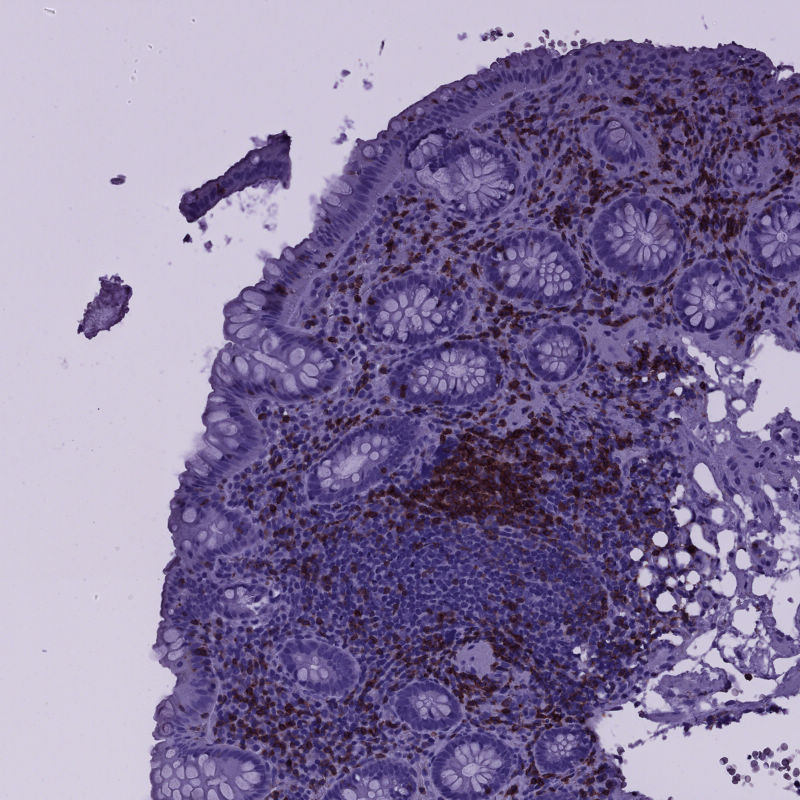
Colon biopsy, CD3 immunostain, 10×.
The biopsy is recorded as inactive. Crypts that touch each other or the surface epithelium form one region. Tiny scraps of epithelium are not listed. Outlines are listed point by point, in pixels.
Epithelium:
(567, 56) (539, 47) (500, 58) (444, 85) (396, 116) (375, 138) (361, 141) (342, 175) (314, 204) (310, 233) (277, 256) (266, 254) (260, 279) (224, 306) (226, 343) (211, 367) (201, 417) (204, 431) (185, 461) (168, 522) (175, 556) (164, 569) (161, 620) (152, 648) (175, 683) (154, 714) (151, 799) (260, 799) (270, 786) (269, 771) (255, 755) (198, 740) (217, 689) (200, 626) (214, 616) (258, 619) (270, 608) (270, 592) (259, 582) (227, 583) (211, 573) (218, 557) (255, 540) (252, 524) (227, 508) (218, 490) (261, 446) (249, 406) (265, 397) (307, 401) (330, 391) (342, 375) (333, 349) (292, 329) (287, 320) (311, 279) (367, 220) (380, 192) (402, 172) (411, 172) (445, 213) (460, 221) (484, 222) (519, 197) (517, 162) (505, 149) (476, 137) (472, 124) (517, 93) (561, 80)
(588, 129) (587, 137) (602, 157) (612, 163) (626, 166) (645, 160) (651, 155) (648, 142) (616, 115) (600, 119)
(289, 135) (283, 132) (273, 133) (263, 147) (252, 150) (223, 176) (197, 191) (185, 192) (180, 202) (182, 214) (193, 221) (227, 194) (241, 193) (251, 187) (276, 182) (287, 186) (291, 168)
(482, 260) (484, 276) (496, 290) (539, 306) (574, 300) (583, 283) (575, 254) (542, 229) (528, 228) (502, 238)
(624, 197) (597, 218) (591, 231) (593, 246) (616, 274) (637, 282) (655, 280) (679, 260) (684, 247) (680, 223) (657, 198)
(778, 200) (754, 218) (747, 242) (760, 269) (784, 279) (799, 274) (799, 203)
(463, 295) (438, 277) (414, 273) (376, 288) (367, 299) (365, 316) (384, 341) (416, 346) (445, 335) (467, 318)
(502, 370) (486, 346) (472, 340) (456, 340) (425, 349) (401, 363) (389, 377) (387, 386) (393, 396) (414, 404) (474, 405) (497, 392)
(551, 325) (527, 349) (527, 359) (534, 372) (544, 380) (562, 382) (575, 375) (584, 357) (584, 342) (572, 327)
(715, 262) (699, 263) (685, 272) (673, 292) (674, 309) (691, 334) (723, 331) (743, 312) (744, 296) (734, 277)
(416, 426) (407, 419) (391, 417) (371, 421) (354, 430) (312, 467) (309, 492) (321, 502) (332, 503) (377, 483) (411, 453) (417, 439)
(280, 655) (292, 680) (316, 695) (340, 694) (348, 690) (356, 678) (350, 657) (324, 643) (296, 640) (290, 642)
(416, 784) (401, 762) (377, 760) (356, 769) (323, 799) (414, 799)
(394, 701) (398, 715) (411, 726) (422, 731) (451, 728) (458, 723) (462, 716) (460, 704) (455, 696) (445, 687) (432, 681) (416, 682) (409, 685) (399, 693)
(508, 747) (489, 734) (461, 735) (438, 753) (432, 764) (432, 781) (448, 799) (487, 799) (505, 785) (511, 774) (513, 756)
(585, 730) (570, 726) (547, 730) (535, 746) (535, 758) (540, 767) (549, 772) (564, 772) (582, 763) (591, 747) (591, 739)
Epithelium makes up about 30% of the tissue, in 16 regions, 4 cut by the border.